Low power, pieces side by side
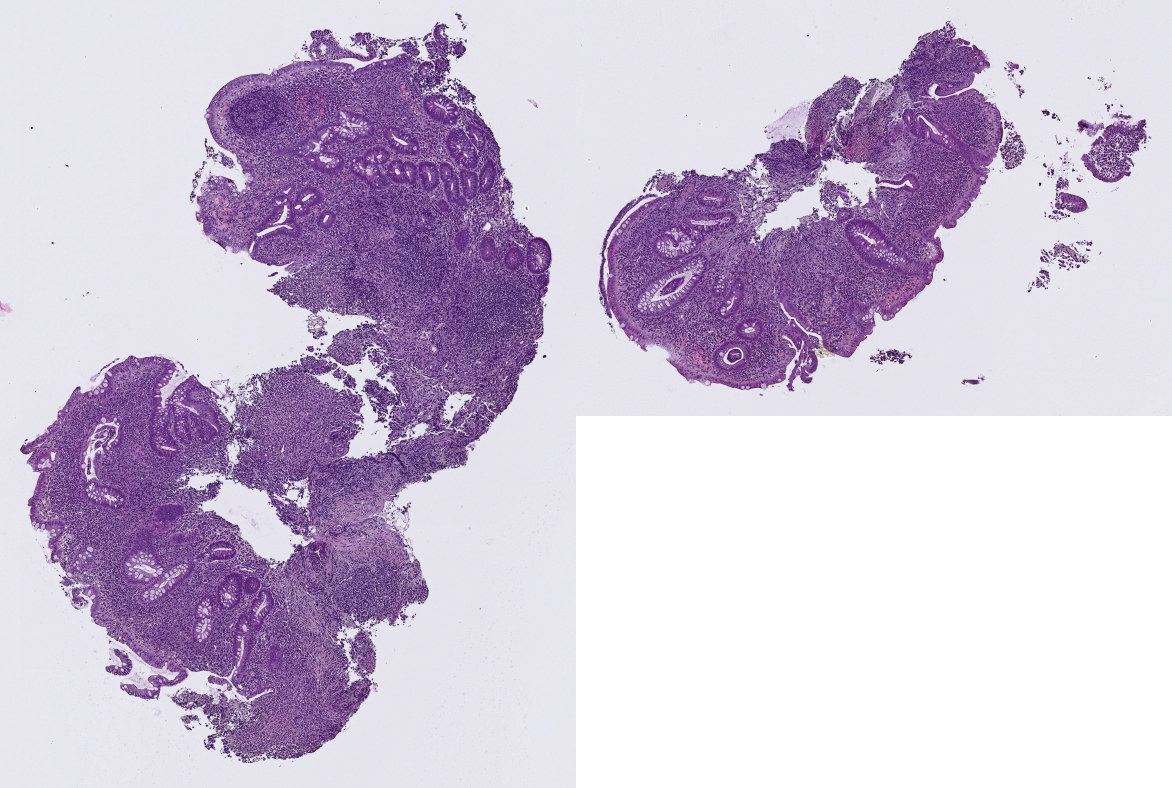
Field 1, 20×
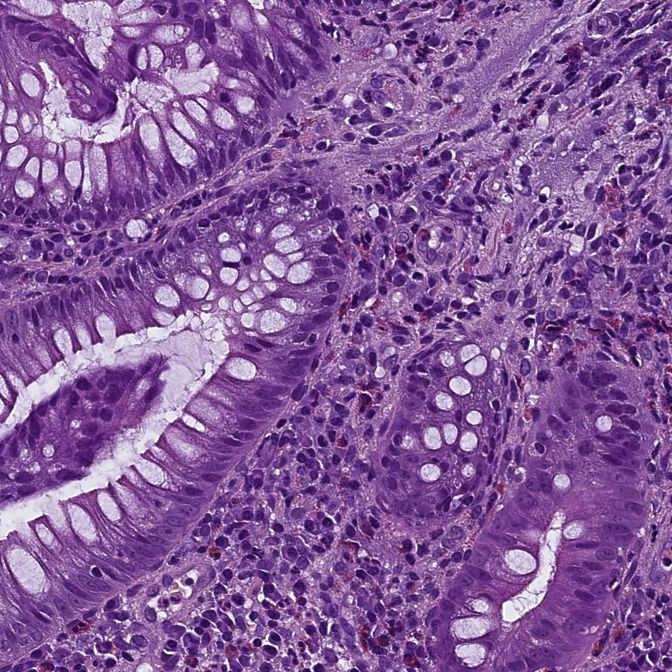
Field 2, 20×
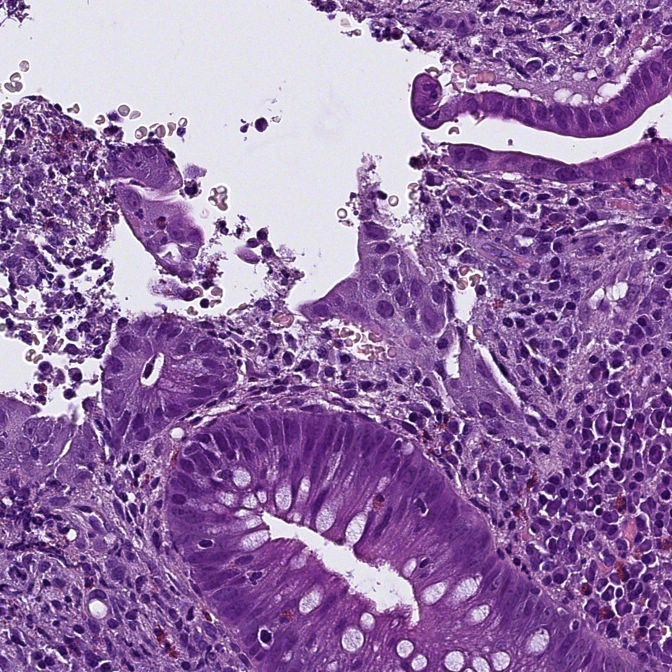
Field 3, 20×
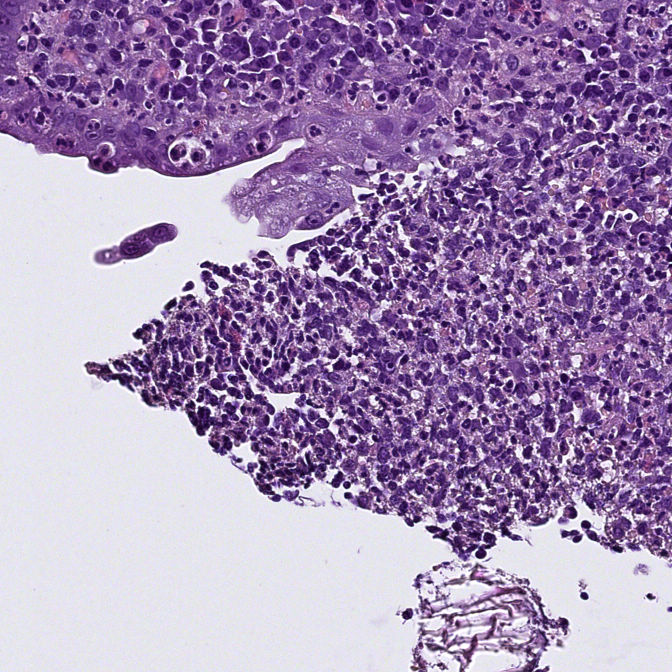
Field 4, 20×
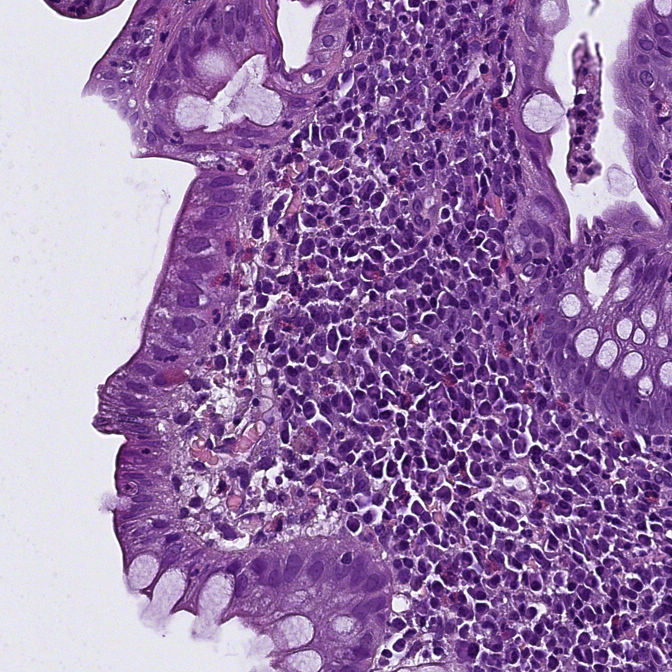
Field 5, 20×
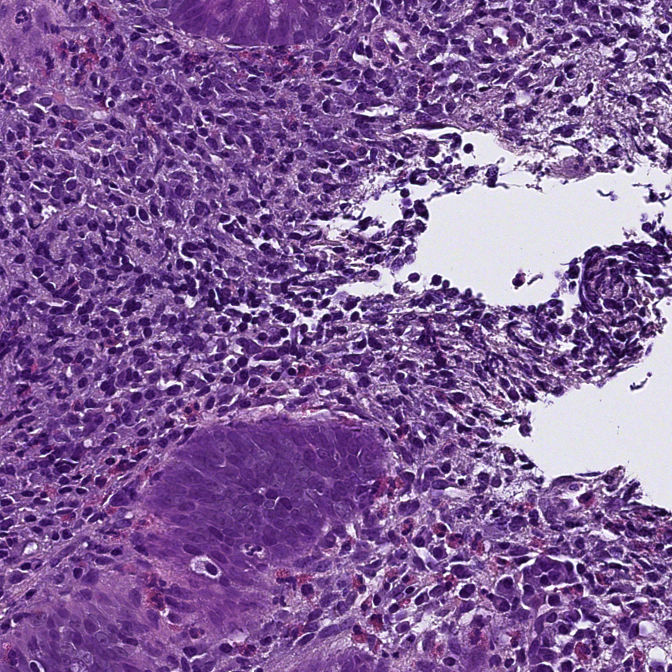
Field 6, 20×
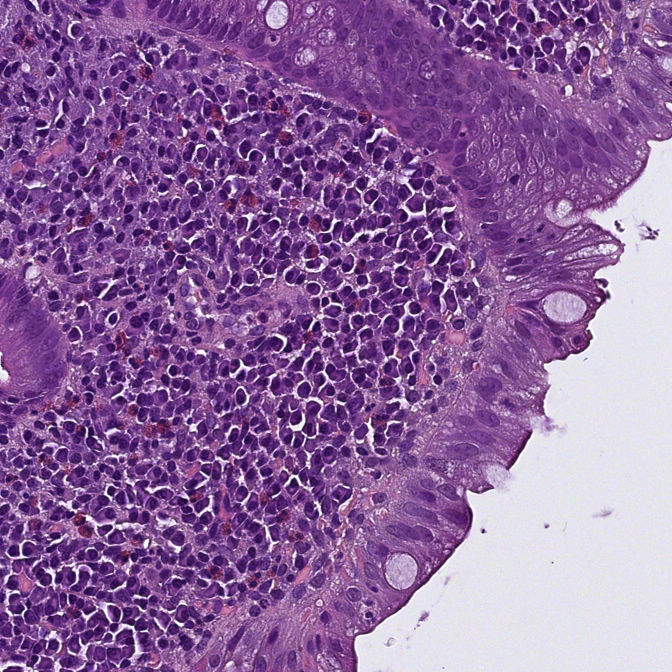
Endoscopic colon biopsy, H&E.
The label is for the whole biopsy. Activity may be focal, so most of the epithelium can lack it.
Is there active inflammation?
Active colitis: neutrophils are present within the epithelium.